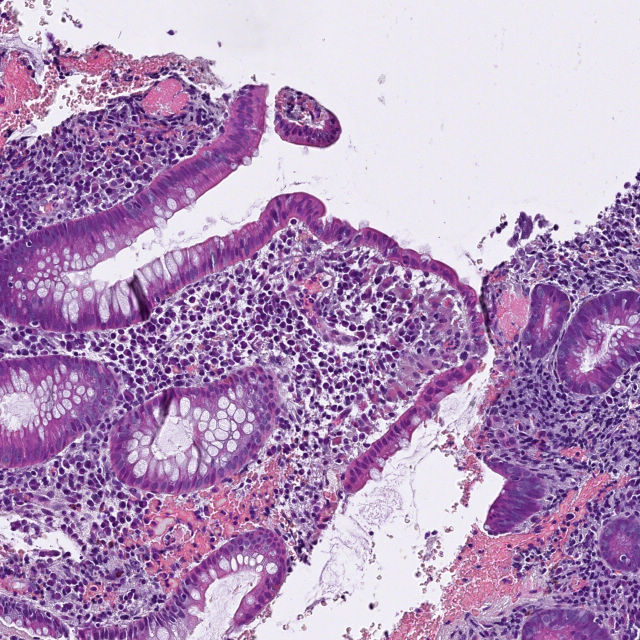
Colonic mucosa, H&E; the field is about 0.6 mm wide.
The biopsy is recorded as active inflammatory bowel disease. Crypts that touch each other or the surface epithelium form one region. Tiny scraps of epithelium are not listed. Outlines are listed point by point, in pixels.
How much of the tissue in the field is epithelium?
About 30%.
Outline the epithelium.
0,254 0,315 14,323 34,324 60,333 113,330 136,324 188,284 247,259 279,230 292,224 302,224 329,244 372,249 390,262 443,280 458,292 466,308 470,340 460,356 462,362 428,383 406,412 348,466 341,484 344,491 354,494 369,481 379,481 386,463 410,445 413,433 421,426 426,427 429,420 438,419 440,402 481,370 489,348 477,294 452,268 428,253 403,247 374,228 355,228 344,219 327,217 322,201 306,192 278,195 267,204 257,220 226,235 212,236 192,246 168,251 140,267 128,279 111,285 105,283 101,288 94,280 76,284 70,279 71,275 90,273 97,264 114,258 141,234 156,228 160,221 193,205 255,153 268,126 266,99 269,92 263,84 248,84 236,94 226,129 194,157 165,171 128,201 98,214 43,228
274,113 273,124 276,133 283,140 294,145 323,149 334,144 342,131 338,118 331,111 320,127 290,121 279,111
114,374 98,362 69,355 0,361 0,404 5,396 27,395 37,411 14,430 2,419 0,406 0,468 51,459 97,425 119,395
274,374 248,366 209,385 171,388 128,413 111,439 118,477 180,495 234,475 273,432 283,403; excluding 169,416 176,417 180,424 187,422 190,425 191,443 182,452 184,457 182,460 176,454 159,458 154,450 159,443 160,431
552,284 542,284 533,290 521,335 525,350 536,359 544,357 558,340 571,306 567,295
635,291 612,292 590,300 567,329 558,349 556,370 574,393 602,393 639,362 639,294
494,458 488,465 503,478 504,486 489,509 483,529 490,535 500,536 511,532 539,510 544,500 545,483 517,464
0,591 1,618 38,636 54,639 70,638 70,630 58,618 11,594
286,545 277,533 264,527 239,533 187,572 164,606 130,623 86,626 76,631 75,639 186,639 202,622 197,614 205,612 206,592 212,583 255,574 257,581 249,584 251,588 230,623 239,630 278,595 289,568
521,633 521,639 613,639 590,612 574,608 542,609
618,518 603,530 599,539 601,555 610,566 619,571 639,570 639,522 632,518